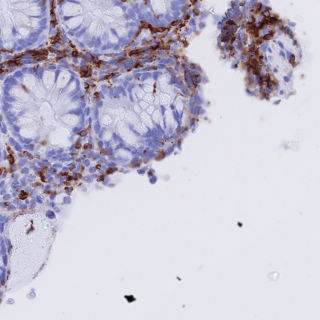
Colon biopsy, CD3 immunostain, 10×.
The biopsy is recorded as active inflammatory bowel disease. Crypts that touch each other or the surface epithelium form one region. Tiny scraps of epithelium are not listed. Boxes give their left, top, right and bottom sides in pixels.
Epithelium:
left=0, top=0, right=51, bottom=54
left=1, top=61, right=90, bottom=163
left=57, top=0, right=191, bottom=53
left=91, top=68, right=204, bottom=171
left=0, top=216, right=14, bottom=307
Epithelium makes up about 50% of the tissue, in 5 regions, 4 cut by the border.